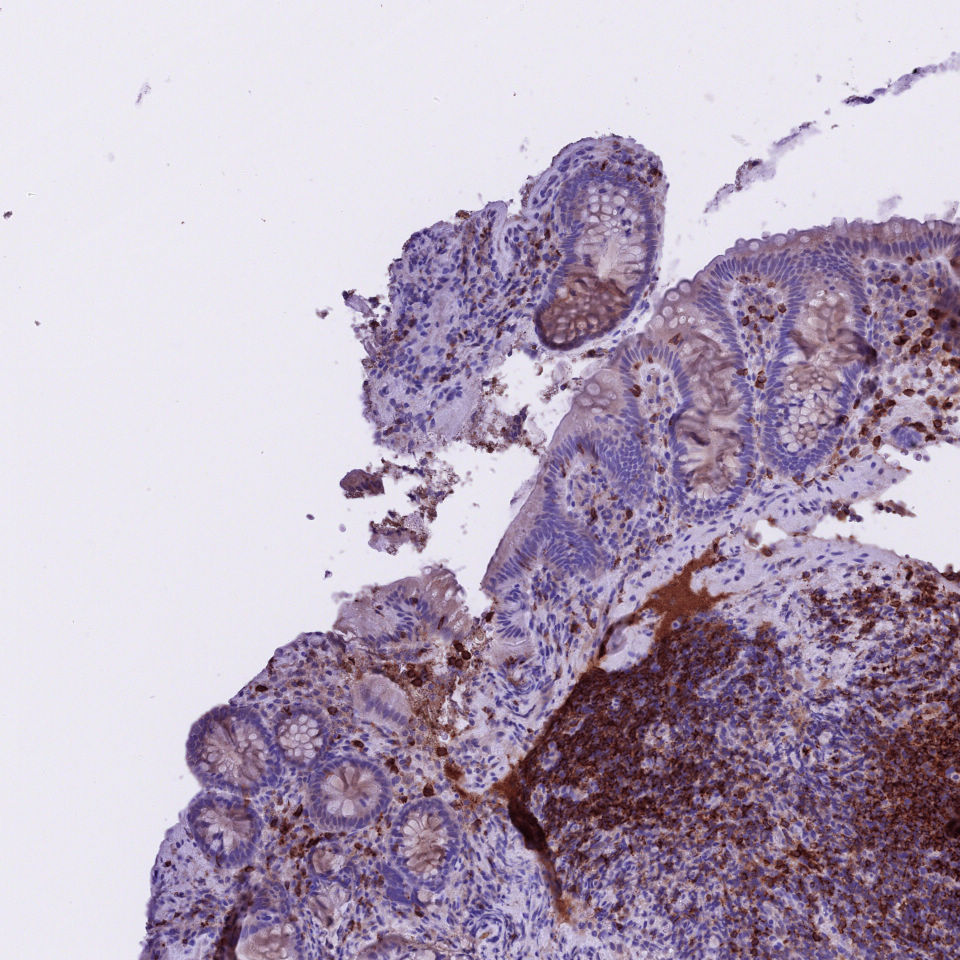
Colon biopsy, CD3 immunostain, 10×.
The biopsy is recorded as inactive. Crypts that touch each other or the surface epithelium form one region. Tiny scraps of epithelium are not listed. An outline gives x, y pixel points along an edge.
Epithelium:
959,222 835,221 738,241 668,289 644,329 605,352 554,431 481,582 491,601 493,660 511,687 525,692 535,679 530,596 521,583 541,565 563,579 595,578 610,568 607,553 566,507 571,472 601,468 620,500 652,490 642,372 661,367 681,396 668,436 683,517 705,522 735,511 754,476 756,438 731,294 752,281 775,290 783,311 767,370 761,450 780,476 802,481 840,443 860,376 875,361 866,340 872,308 863,261 943,257 959,278
625,169 593,164 559,192 562,262 533,314 538,337 552,351 610,334 650,282 664,207
476,631 461,586 442,566 383,587 364,585 342,603 333,621 339,631 373,648 439,641 457,646
330,724 309,704 284,707 269,728 253,709 224,705 191,726 187,762 203,784 255,796 279,782 283,766 314,768 328,747
345,755 333,758 311,777 306,806 310,818 323,828 355,831 380,820 392,801 392,790 382,768
359,680 355,685 356,707 366,716 384,722 402,734 406,733 413,716 413,708 409,701 377,677
211,793 188,811 191,836 211,863 223,870 238,868 257,853 263,823 255,808 244,800
268,883 249,908 240,931 239,952 245,959 306,959 305,934 288,910 285,893 279,885
326,841 310,852 304,883 321,921 333,926 343,916 354,881 342,848 334,841
439,799 405,805 391,829 388,848 393,861 383,859 376,868 388,879 387,895 395,902 420,906 449,885 459,854 460,828
137,959 198,959 178,956 163,939 157,936 151,936 146,939
405,945 400,938 387,936 369,946 358,959 394,959 402,957
Epithelium makes up about 25% of the tissue, in 12 regions, 4 cut by the border.